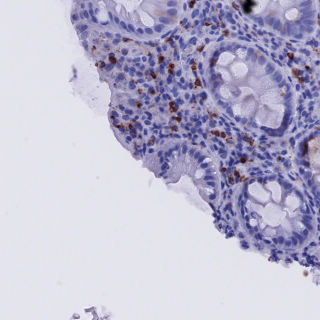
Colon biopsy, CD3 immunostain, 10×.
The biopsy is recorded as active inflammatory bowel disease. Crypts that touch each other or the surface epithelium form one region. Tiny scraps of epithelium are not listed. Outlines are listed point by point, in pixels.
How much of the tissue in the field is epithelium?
About 40%.
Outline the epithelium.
71,19 80,32 95,27 155,37 181,15 182,0 141,0 132,8 116,0 73,0
217,46 209,57 207,75 219,107 247,128 269,136 286,132 293,121 294,93 283,74 249,45
237,0 258,25 293,39 303,38 315,25 315,0
151,157 148,167 156,176 168,183 188,180 204,204 212,210 216,209 220,195 216,167 205,153 184,142 176,142 160,148
249,178 237,198 240,220 248,234 270,249 293,250 306,243 314,232 314,214 305,194 277,174
319,128 306,136 300,143 297,150 297,164 300,173 304,178 307,187 318,199